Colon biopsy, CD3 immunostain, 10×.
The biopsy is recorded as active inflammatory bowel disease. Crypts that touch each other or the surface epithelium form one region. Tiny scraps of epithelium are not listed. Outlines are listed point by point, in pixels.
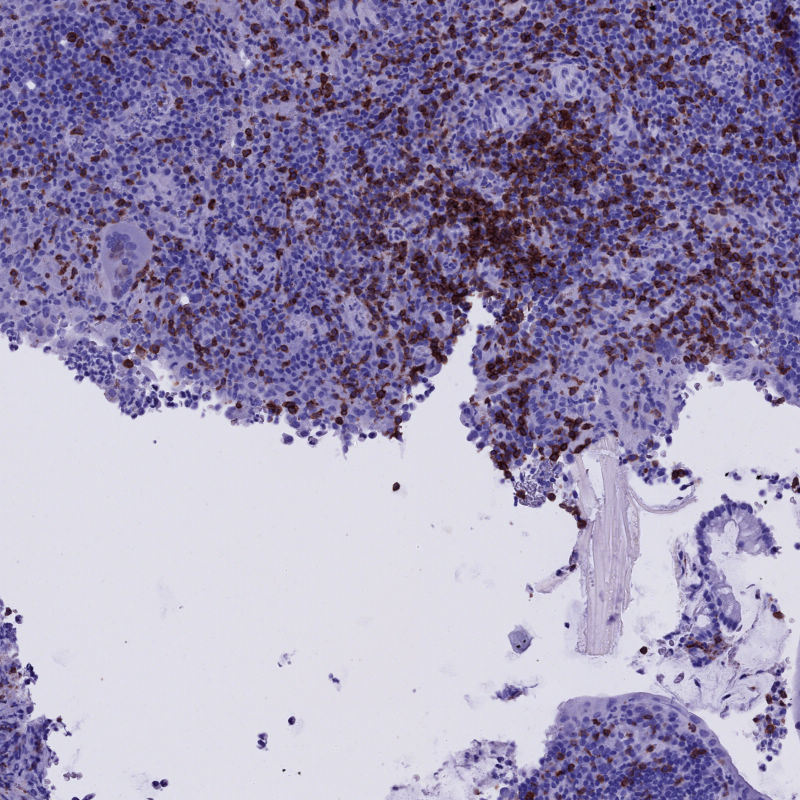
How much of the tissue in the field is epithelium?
Under 5%.
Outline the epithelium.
(721, 370) (722, 375) (727, 378) (760, 378) (770, 381) (790, 406) (799, 407) (799, 397) (793, 392) (784, 378) (765, 362) (754, 359) (736, 359)
(746, 502) (728, 500) (718, 505) (695, 530) (698, 563) (684, 588) (686, 618) (696, 624) (690, 632) (693, 637) (714, 644) (730, 639) (743, 624) (742, 605) (714, 560) (714, 540) (733, 535) (737, 554) (772, 556) (777, 551) (771, 530)
(545, 729) (550, 739) (563, 740) (571, 736) (585, 717) (596, 710) (626, 702) (652, 703) (665, 708) (691, 726) (698, 739) (715, 756) (722, 770) (728, 775) (738, 799) (773, 799) (752, 786) (740, 773) (720, 736) (702, 716) (682, 702) (657, 690) (626, 691) (611, 695) (582, 694) (570, 697) (556, 707) (552, 722)